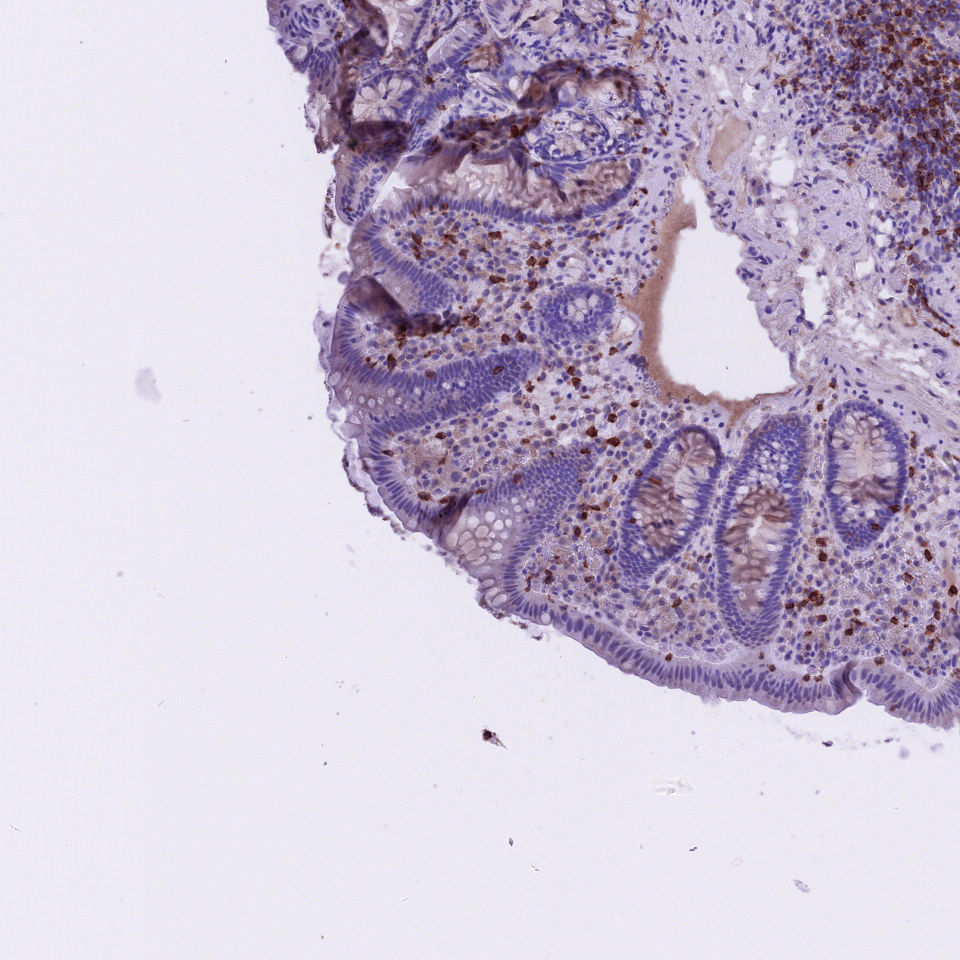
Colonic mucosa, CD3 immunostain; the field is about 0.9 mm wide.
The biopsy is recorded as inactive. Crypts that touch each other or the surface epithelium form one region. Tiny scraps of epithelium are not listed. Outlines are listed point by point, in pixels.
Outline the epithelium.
265,0 275,43 308,81 304,119 316,151 336,150 334,208 351,229 350,269 322,345 326,378 345,410 342,431 357,446 359,470 404,529 449,555 495,617 515,618 534,633 551,626 657,687 703,702 751,700 781,713 834,716 865,697 906,723 959,728 959,624 959,664 933,690 880,659 851,659 810,676 773,658 808,519 815,439 802,413 771,414 749,433 721,497 712,535 715,595 737,652 724,662 659,653 526,582 531,555 596,469 597,443 546,449 485,487 438,501 416,489 398,457 400,437 486,408 551,361 525,346 420,371 378,361 367,348 368,322 422,335 456,301 453,285 404,255 390,234 436,212 541,228 614,209 643,171 627,157 649,134 638,80 564,59 536,68 514,61 496,28 522,0 485,0 485,16 464,13 425,61 422,77 406,67 367,73 382,47 328,0; excluding 437,132 449,110 455,105 464,104 474,91 495,96 523,110 548,112 537,127 522,136 521,148 509,145 500,150 488,150 475,143 446,140
374,0 394,13 396,30 392,54 398,59 408,57 427,30 434,0
613,291 597,283 549,289 538,296 533,314 538,326 556,340 584,342 613,328 617,303
700,425 666,437 628,491 618,566 633,582 650,578 706,525 724,454
851,400 828,421 825,493 835,531 851,552 860,552 877,541 901,508 908,452 893,415 875,403
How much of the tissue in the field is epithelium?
About 40%.